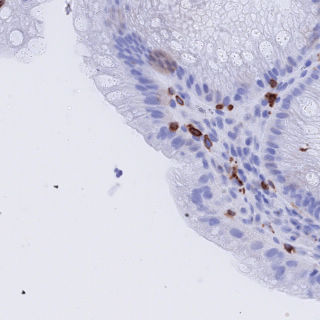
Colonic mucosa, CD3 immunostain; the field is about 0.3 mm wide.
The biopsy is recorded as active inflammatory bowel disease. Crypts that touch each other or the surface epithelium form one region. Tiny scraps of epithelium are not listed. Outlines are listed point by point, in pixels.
Epithelium:
0,0 0,55 10,51 18,53 31,40 43,36 43,21 32,10 51,0
68,1 64,11 72,15 77,43 88,52 82,60 96,88 150,147 181,165 170,168 189,226 239,255 243,274 319,301 318,265 257,238 221,211 210,156 172,117 166,86 170,81 178,91 223,110 276,89 319,44 319,0 289,0 283,12 274,4 263,8 264,0 259,10 255,0
319,63 284,96 262,147 263,167 286,201 318,223
Epithelium makes up about 80% of the tissue, in 3 regions, 3 cut by the border.